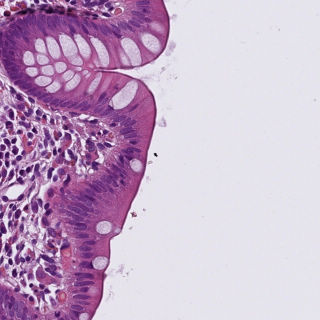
Colon biopsy, H&E, 10×.
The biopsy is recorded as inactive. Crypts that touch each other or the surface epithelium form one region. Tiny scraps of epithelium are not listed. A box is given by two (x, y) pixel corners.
Epithelium:
(0, 0)-(171, 319)
Epithelium makes up about 60% of the tissue, in 1 region, 1 cut by the border.